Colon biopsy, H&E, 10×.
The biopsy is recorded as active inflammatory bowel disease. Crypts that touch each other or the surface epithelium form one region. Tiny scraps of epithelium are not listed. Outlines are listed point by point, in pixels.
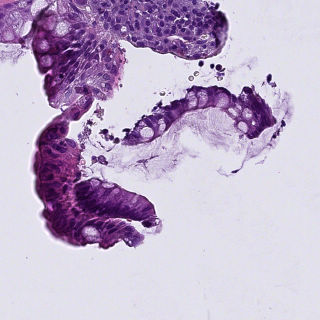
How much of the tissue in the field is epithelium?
About 50%.
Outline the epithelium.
(0, 0) (0, 46) (32, 52) (47, 97) (61, 112) (38, 139) (34, 159) (36, 190) (48, 228) (75, 246) (138, 245) (141, 234) (114, 220) (152, 228) (157, 217) (153, 204) (102, 179) (79, 182) (80, 151) (67, 135) (69, 124) (78, 121) (96, 98) (112, 94) (121, 65) (117, 44) (92, 19) (91, 0)
(273, 119) (263, 100) (247, 89) (236, 94) (220, 86) (194, 86) (182, 98) (144, 117) (126, 136) (125, 141) (131, 146) (146, 145) (175, 127) (188, 114) (207, 110) (218, 110) (231, 120) (234, 129) (241, 136) (250, 139) (258, 137)